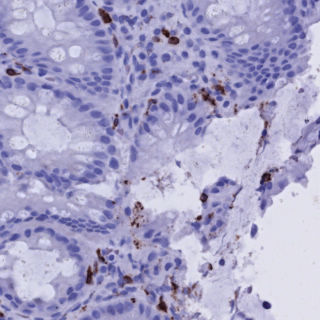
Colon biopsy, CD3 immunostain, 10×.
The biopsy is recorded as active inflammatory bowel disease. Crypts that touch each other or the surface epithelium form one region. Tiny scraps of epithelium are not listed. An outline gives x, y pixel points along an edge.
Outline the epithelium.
0,0 1,45 37,73 0,75 0,297 51,315 93,283 89,248 119,234 133,184 203,144 214,115 167,91 123,150 119,62 89,1
180,0 192,28 220,53 250,107 276,102 311,69 310,25 297,0
319,115 313,120 308,118 303,120 305,125 301,134 292,144 293,154 290,157 292,167 286,169 283,166 270,166 260,175 254,191 258,194 258,208 261,211 271,204 271,197 280,193 291,181 303,186 307,184 306,172 312,165 309,153 319,143
154,307 140,299 129,299 96,306 79,319 163,319
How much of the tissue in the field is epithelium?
About 55%.